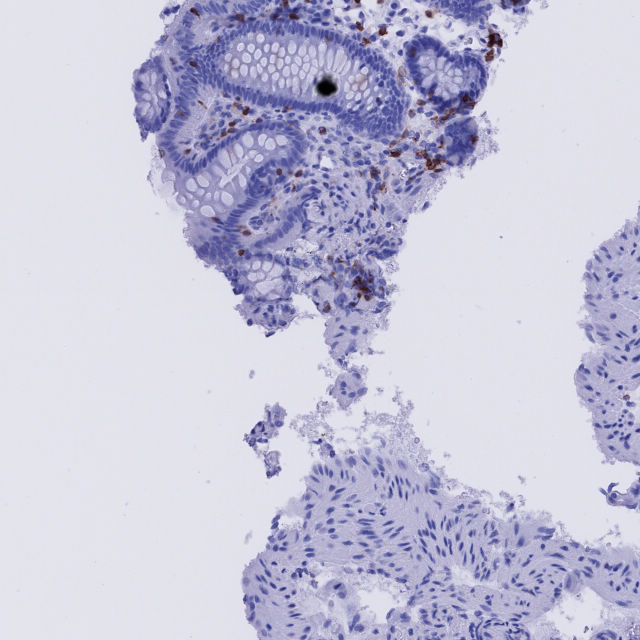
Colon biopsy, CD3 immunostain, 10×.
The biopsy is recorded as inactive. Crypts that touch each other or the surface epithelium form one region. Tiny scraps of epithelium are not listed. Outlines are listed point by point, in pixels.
Epithelium:
186,0 160,52 134,75 133,113 140,128 156,137 161,179 185,210 193,253 220,269 245,303 272,308 297,290 291,267 276,252 322,226 330,203 310,187 270,230 253,234 248,218 303,161 310,143 292,122 258,120 197,153 194,130 207,103 225,97 331,114 360,136 379,140 406,124 407,94 390,61 341,31 289,17 259,17 274,0
413,38 405,47 405,64 417,90 445,112 473,108 489,78 483,61 474,54 451,50 431,36
412,0 467,24 482,21 490,10 490,0
468,117 455,119 446,128 446,158 457,167 462,167 467,163 474,153 479,139 478,126 473,119
Epithelium makes up about 30% of the tissue, in 4 regions, 2 cut by the border.